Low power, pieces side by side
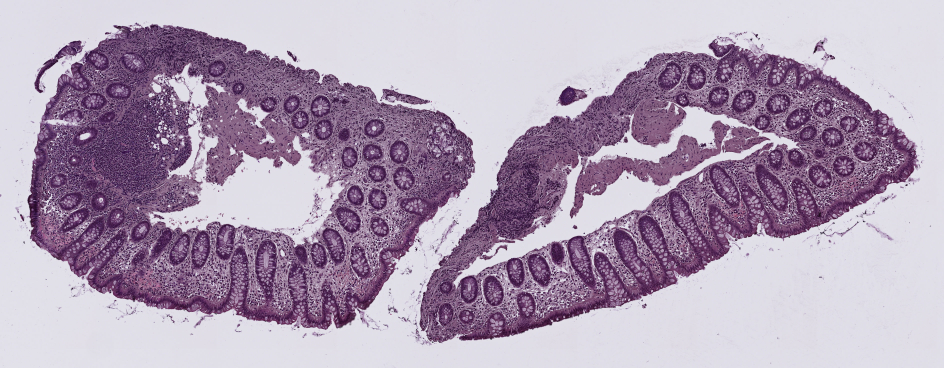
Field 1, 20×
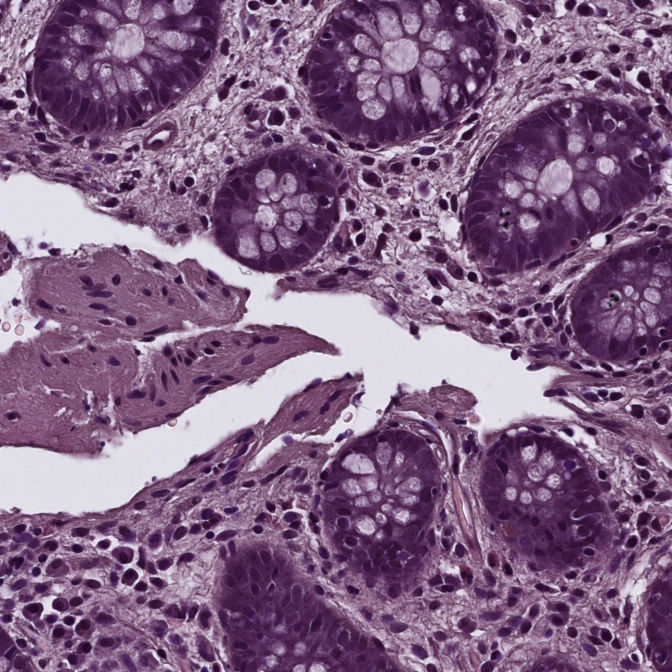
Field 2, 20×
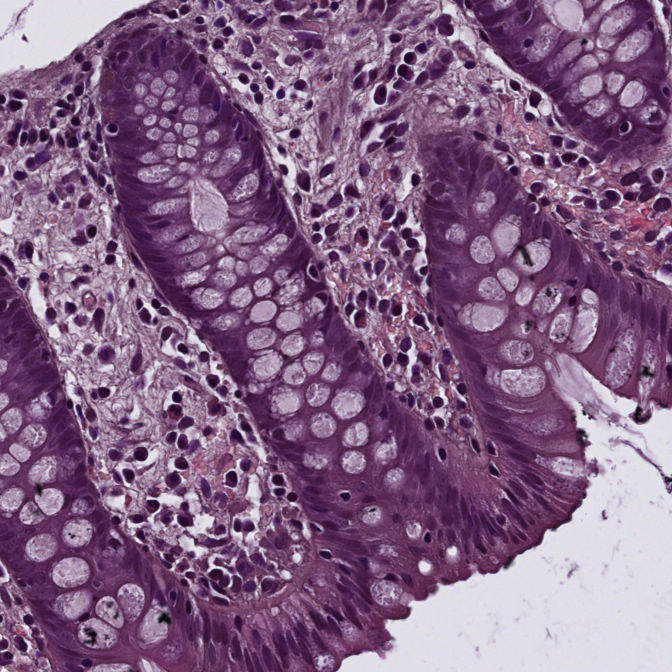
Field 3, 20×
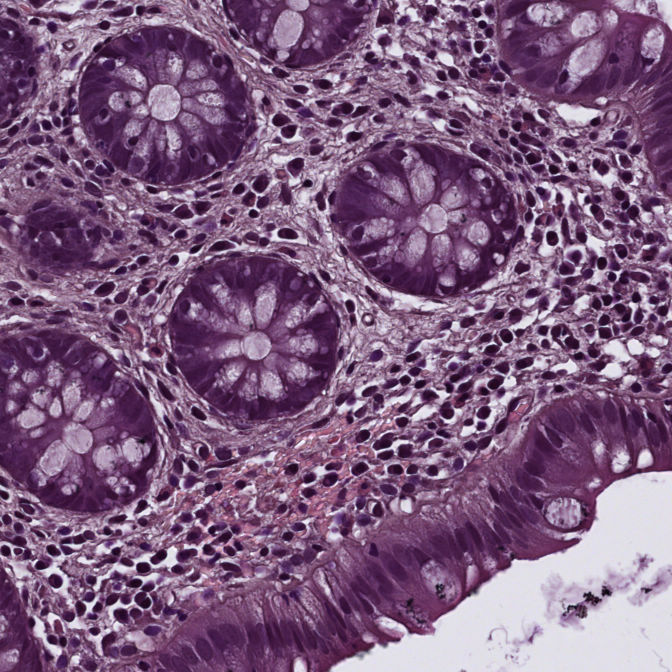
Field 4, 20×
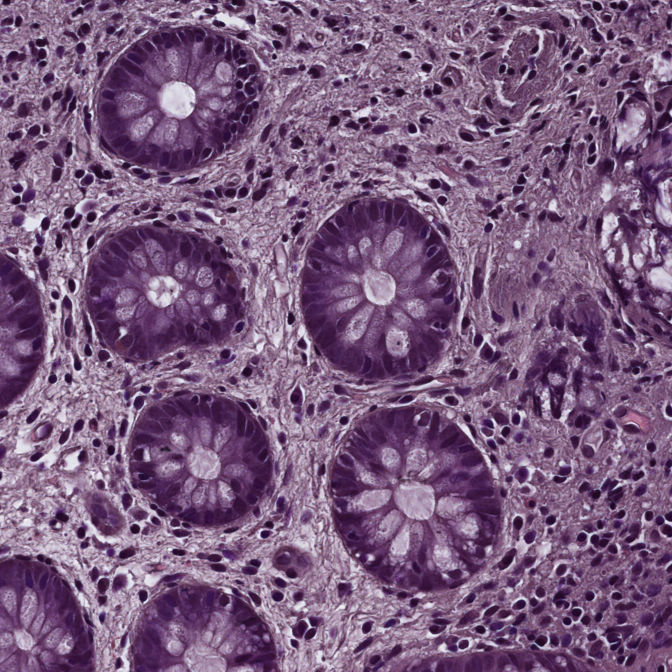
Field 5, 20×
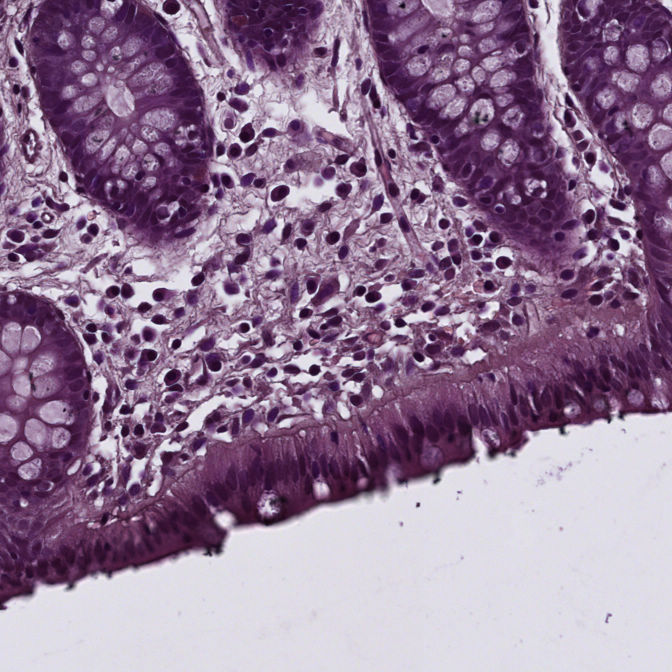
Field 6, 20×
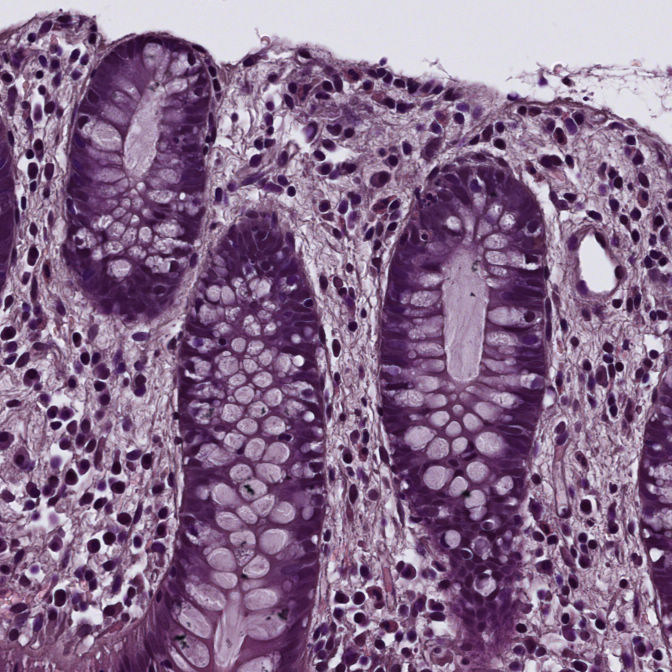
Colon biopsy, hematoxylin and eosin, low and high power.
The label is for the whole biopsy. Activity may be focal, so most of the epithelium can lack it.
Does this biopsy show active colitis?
Inactive: the epithelium is free of neutrophils.